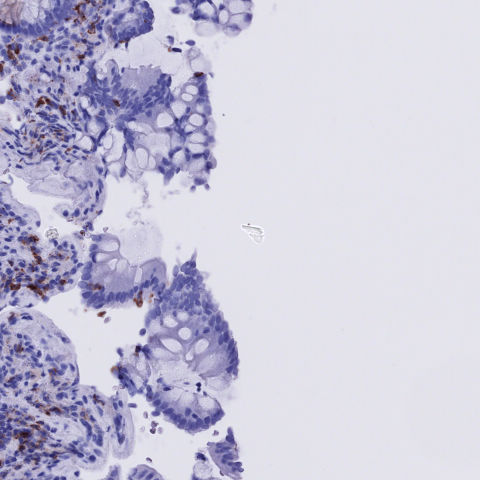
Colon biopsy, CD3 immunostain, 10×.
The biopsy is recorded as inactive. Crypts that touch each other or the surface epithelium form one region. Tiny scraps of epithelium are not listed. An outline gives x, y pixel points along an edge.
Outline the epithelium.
0,30 40,37 70,17 72,0 0,0
93,59 79,109 84,118 83,134 99,154 102,174 118,180 129,173 123,157 111,162 106,159 114,144 108,130 115,128 123,134 124,151 145,148 145,137 150,133 167,134 168,156 150,155 146,170 160,174 165,181 187,172 203,182 213,167 214,144 205,74 194,71 186,82 174,87 173,76 159,68 120,66 110,59 101,67
147,0 128,0 122,8 112,13 105,24 108,36 119,42 131,42 149,32 154,26 154,11
186,0 194,20 209,23 219,31 237,34 252,20 253,0 225,0 218,7 212,0
100,233 93,238 79,284 85,305 101,309 148,304 148,337 117,369 122,386 190,434 210,428 224,416 216,399 197,394 185,404 170,396 174,386 163,378 155,388 148,384 151,367 159,361 182,359 202,379 216,377 222,390 238,375 237,344 206,287 197,255 175,265 169,278 158,257 132,264 121,253 117,236
230,429 222,440 209,446 209,453 222,475 233,479 241,479 243,465 240,460 240,450 235,435
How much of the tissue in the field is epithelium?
About 40%.